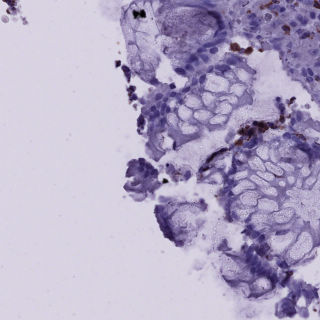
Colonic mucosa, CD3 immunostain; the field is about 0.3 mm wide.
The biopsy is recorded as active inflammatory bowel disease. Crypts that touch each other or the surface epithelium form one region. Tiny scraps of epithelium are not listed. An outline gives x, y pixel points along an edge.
Epithelium:
144,0 153,5 160,45 135,29 124,49 151,88 140,117 146,155 159,167 131,160 125,190 153,195 161,170 214,187 226,222 243,237 237,248 218,248 223,282 251,303 276,299 278,319 319,313 319,288 297,275 319,251 319,140 309,134 319,121 282,95 258,94 255,44 216,60 230,39 229,0
163,196 155,208 162,231 166,237 182,244 190,242 201,233 205,223 203,220 198,220 193,225 181,217 181,213 187,209 197,209 204,212 207,208 206,205 201,201 178,200 172,196
Epithelium makes up about 70% of the tissue, in 2 regions, 1 cut by the border.